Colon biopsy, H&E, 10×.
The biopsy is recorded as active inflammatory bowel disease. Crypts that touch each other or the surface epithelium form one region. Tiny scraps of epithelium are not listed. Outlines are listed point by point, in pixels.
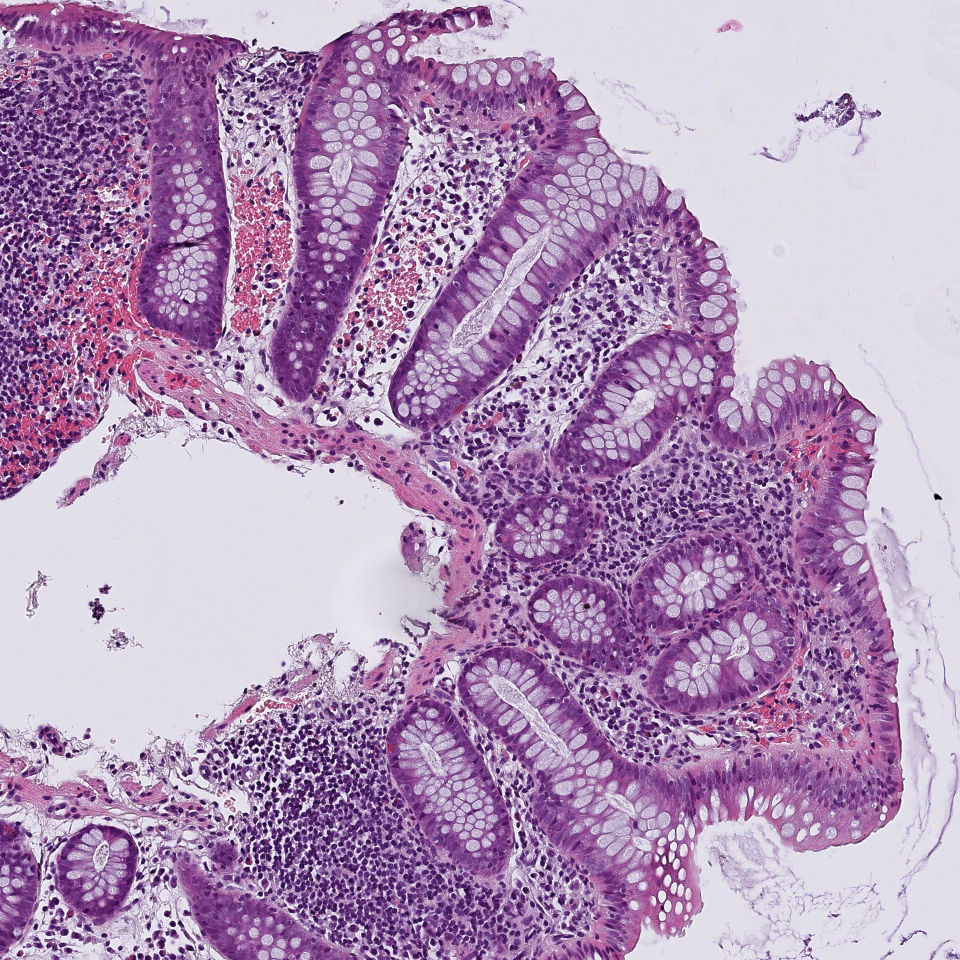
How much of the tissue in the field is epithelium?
About 40%.
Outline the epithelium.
0,6 0,28 20,46 120,49 142,59 154,104 152,228 131,283 132,307 164,335 213,348 224,333 232,251 216,84 223,62 242,43 159,30 97,6
404,10 375,24 362,22 328,46 296,131 296,271 270,342 271,365 289,399 304,401 318,381 397,179 411,101 431,93 487,123 539,108 548,114 549,132 422,320 392,377 388,399 398,421 423,431 456,416 525,349 540,317 576,275 625,231 652,225 678,243 683,327 643,337 611,361 552,455 555,468 611,477 643,461 678,417 704,418 714,441 741,451 797,430 830,427 824,478 805,510 795,547 804,570 851,622 868,658 871,749 842,765 803,749 779,748 679,771 652,769 621,757 569,690 527,651 487,650 459,675 464,705 535,778 533,809 549,840 587,869 600,897 593,935 545,959 625,959 644,927 676,935 697,913 702,895 693,846 706,827 764,818 784,844 818,852 861,843 899,812 899,659 874,562 857,531 867,528 866,508 847,500 849,494 868,497 877,420 830,368 798,358 767,368 746,407 734,396 739,316 730,272 684,196 619,159 584,94 540,63 508,57 448,64 413,52 431,37 491,25 487,8; excluding 494,679 503,679 510,682 523,694 552,732 564,743 569,753 567,757 563,756 555,748 552,748 532,726 530,720 521,710 509,704 498,693 493,685; excluding 548,229 547,242 542,247 538,258 522,283 507,300 490,329 464,352 452,353 453,336 464,319 500,285 514,255 531,237
600,521 586,503 559,494 540,495 509,508 497,523 495,539 509,557 534,567 572,557
533,594 528,617 553,646 607,674 624,674 633,667 627,617 608,587 563,577 547,581
748,548 716,534 679,541 655,556 635,581 640,626 670,632 739,598 755,576
797,623 779,601 757,594 675,640 655,666 647,691 662,707 685,715 751,700 796,661 802,641
414,702 387,737 391,773 430,840 473,874 494,878 514,847 502,794 449,707
0,821 0,956 23,935 39,886 39,870 18,824
90,823 73,835 61,851 57,883 65,901 79,912 107,920 120,911 128,898 139,852 131,835 123,829
178,854 175,866 194,918 227,959 361,959 313,937 293,918 260,900 222,890 190,853
211,842 208,847 208,866 216,875 222,875 237,866 239,856 233,844 223,840